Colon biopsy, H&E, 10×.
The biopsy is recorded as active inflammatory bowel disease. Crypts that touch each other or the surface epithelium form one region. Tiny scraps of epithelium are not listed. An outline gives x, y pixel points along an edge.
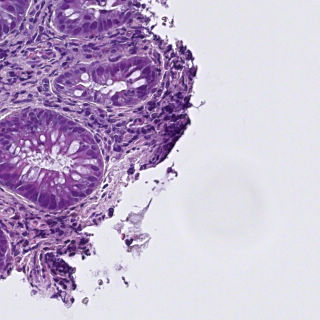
Epithelium:
(0, 121) (3, 186) (52, 212) (87, 199) (99, 187) (103, 177) (99, 145) (76, 122) (37, 107) (19, 110)
(31, 0) (0, 0) (0, 40) (13, 33) (19, 26)
(158, 74) (147, 58) (131, 57) (114, 63) (73, 67) (58, 78) (55, 89) (72, 100) (125, 108) (148, 96)
(55, 24) (70, 37) (88, 38) (118, 28) (135, 12) (130, 0) (61, 0) (55, 9)
Epithelium makes up about 35% of the tissue, in 4 regions, 3 cut by the border.